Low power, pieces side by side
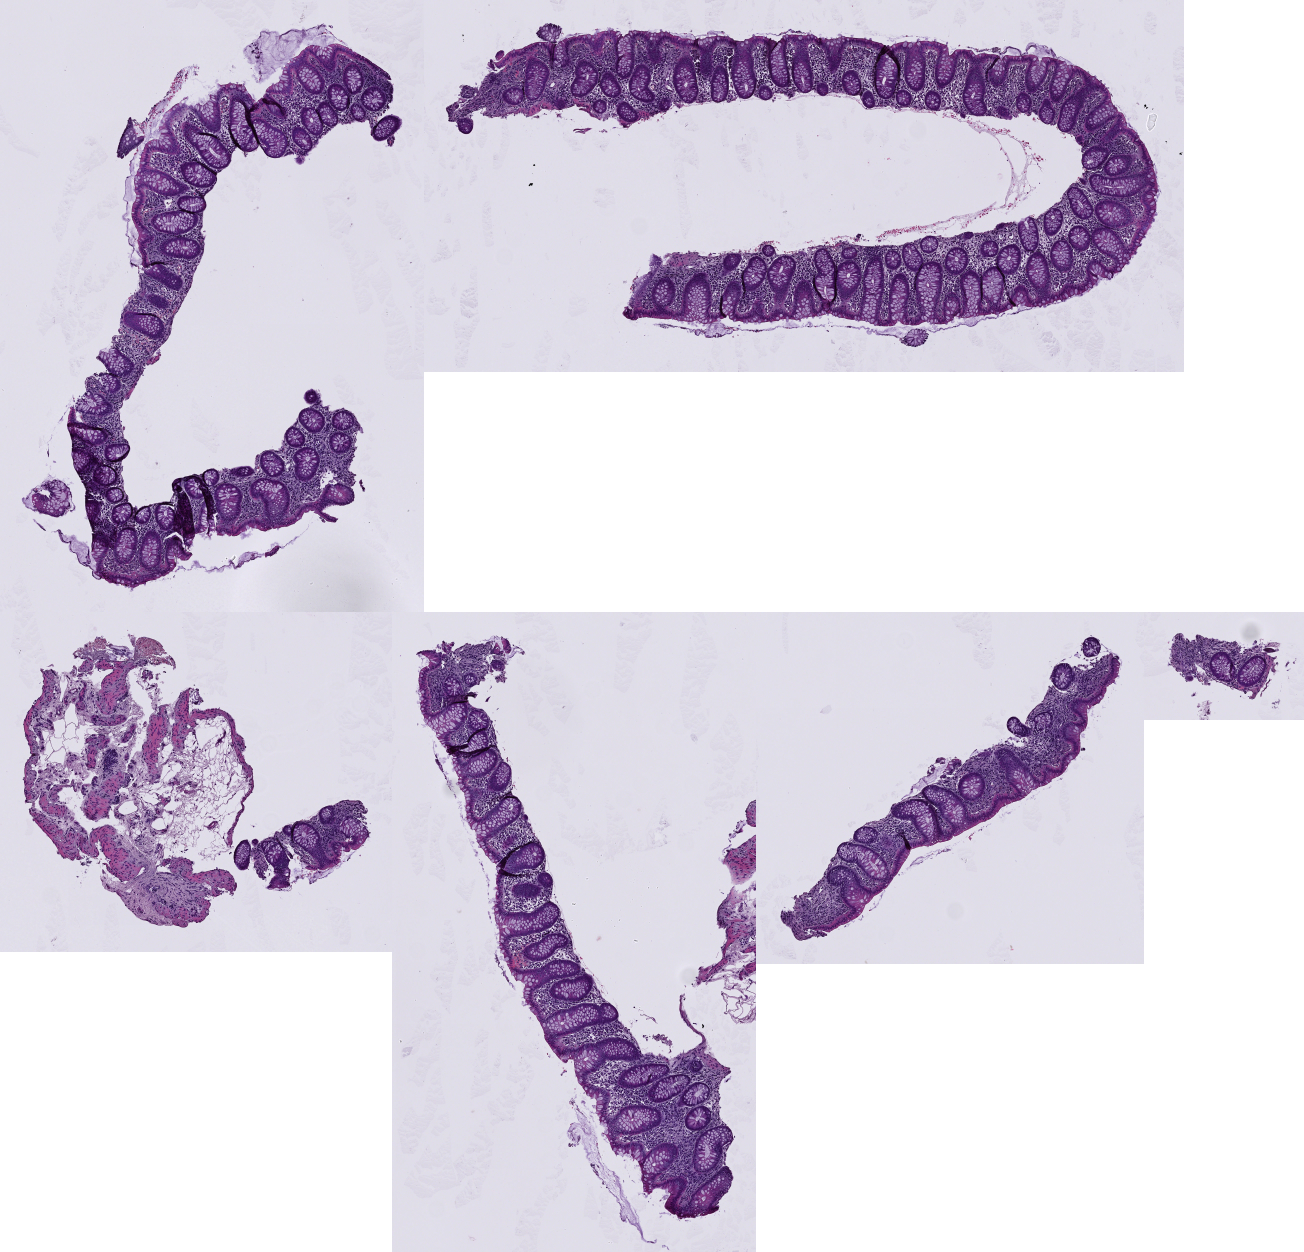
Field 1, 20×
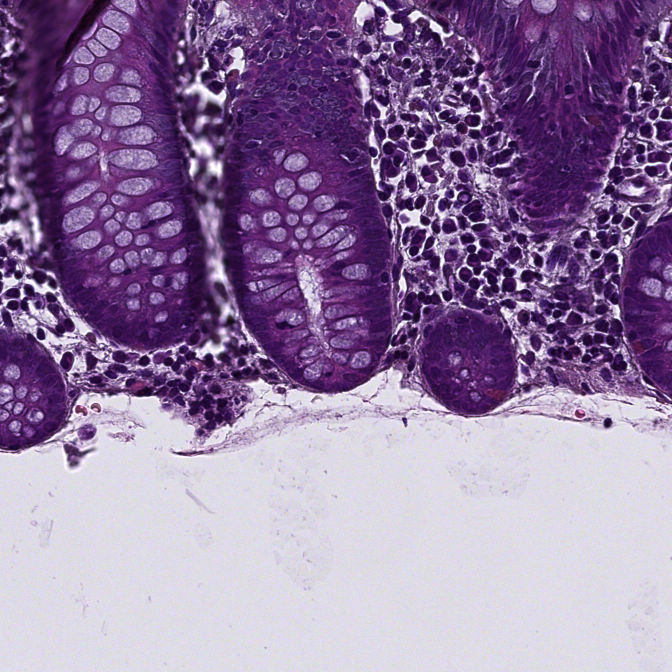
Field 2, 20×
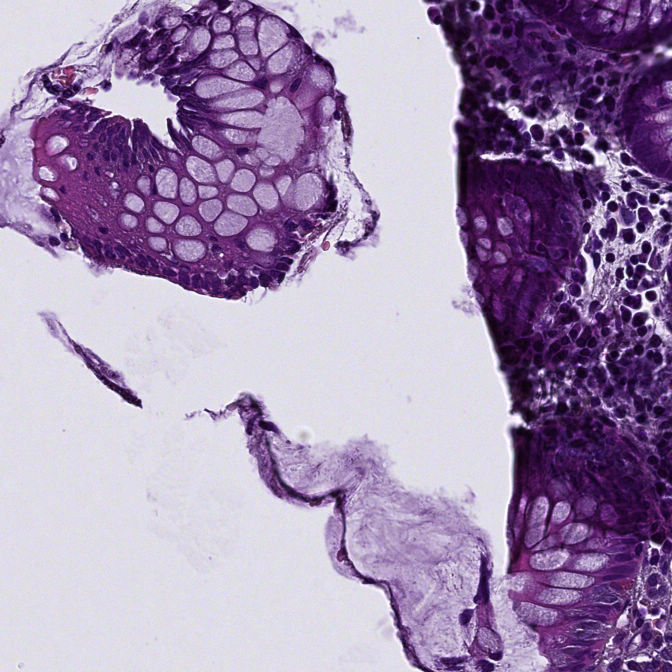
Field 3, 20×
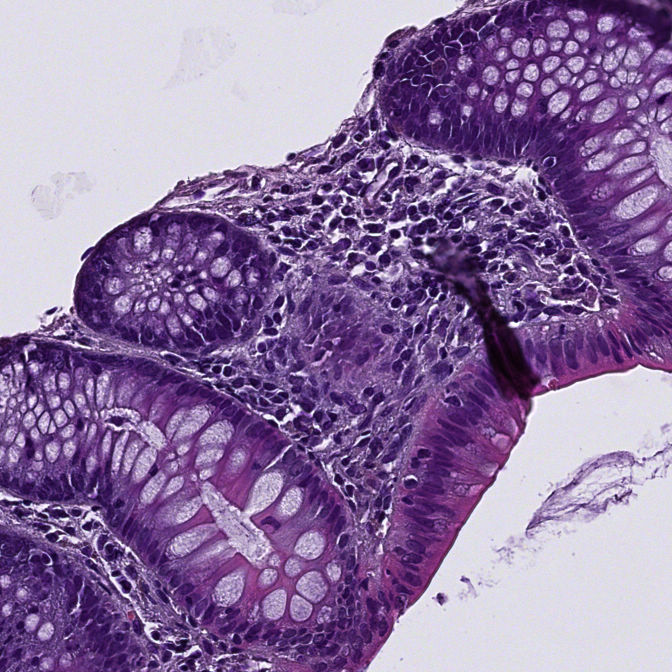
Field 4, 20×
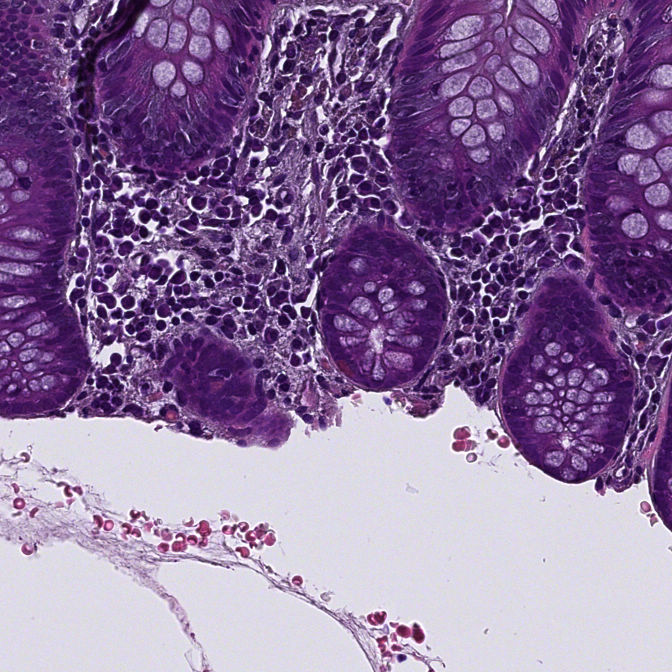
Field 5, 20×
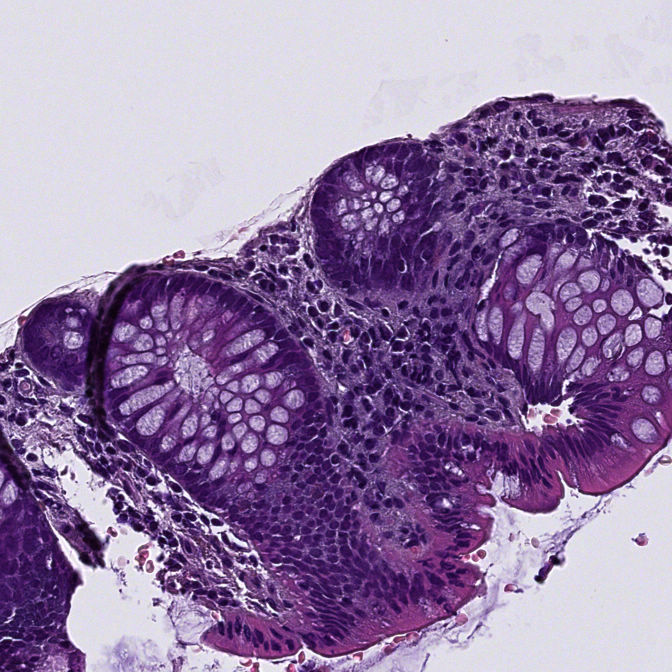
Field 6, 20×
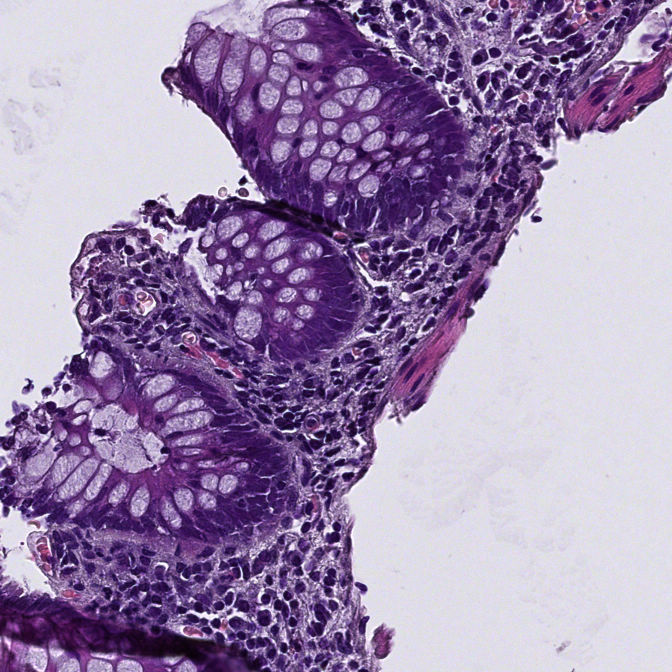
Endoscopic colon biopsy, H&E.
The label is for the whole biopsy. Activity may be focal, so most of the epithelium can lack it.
No active colitis: no neutrophils within the epithelium.